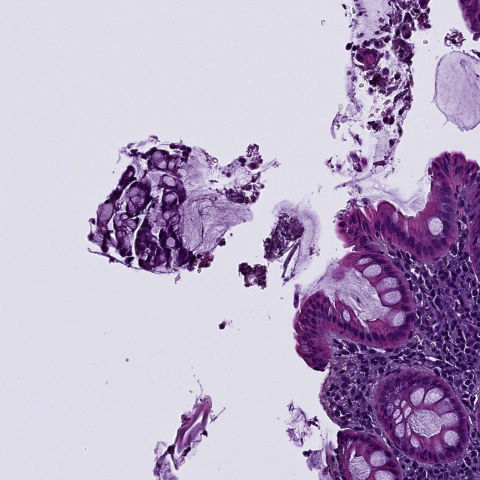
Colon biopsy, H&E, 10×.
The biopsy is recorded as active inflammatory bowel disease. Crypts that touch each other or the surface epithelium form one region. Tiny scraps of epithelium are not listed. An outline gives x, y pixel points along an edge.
Epithelium:
359,49 357,51 356,58 360,63 360,68 366,72 373,71 377,67 383,55 375,49
459,0 464,17 469,23 470,29 474,33 474,36 478,38 479,37 479,0
136,150 116,187 88,219 87,239 101,255 113,247 128,265 136,259 140,269 150,273 191,271 197,257 186,242 190,158 156,147 146,153
477,163 454,152 436,158 428,171 427,203 415,215 407,215 387,201 340,212 336,231 347,253 333,272 333,279 341,283 348,274 355,274 378,297 383,311 364,317 336,291 327,294 321,290 301,306 294,321 296,348 307,365 319,372 325,369 332,355 331,337 376,348 390,348 407,338 416,320 415,305 405,280 386,255 385,245 398,245 423,260 442,254 457,230 458,194 467,199 471,210 469,246 479,280
378,387 377,417 404,454 439,464 451,462 464,452 470,434 469,418 445,382 430,373 406,370
337,436 337,467 342,479 402,479 396,459 373,436 351,431
Epithelium makes up about 35% of the tissue, in 6 regions, 3 cut by the border.